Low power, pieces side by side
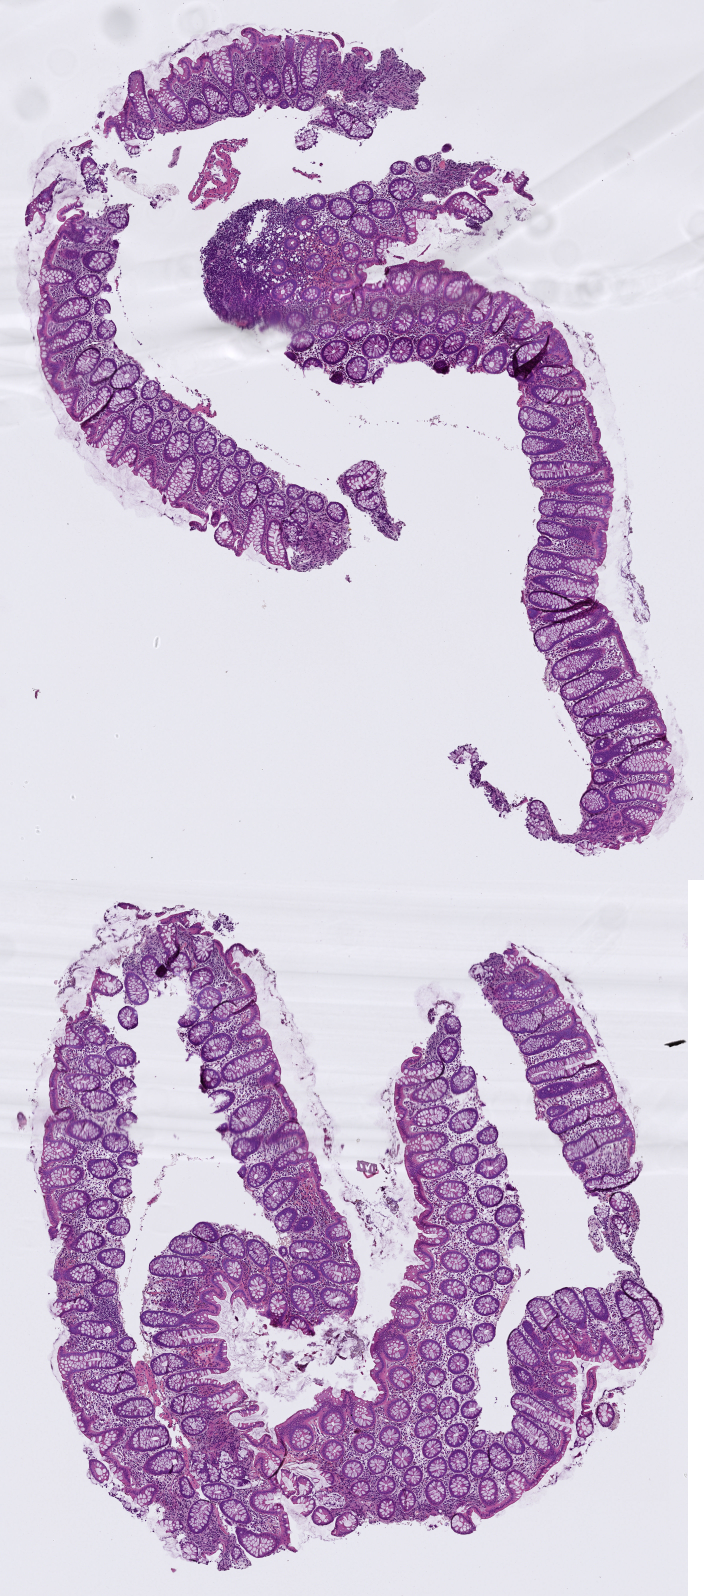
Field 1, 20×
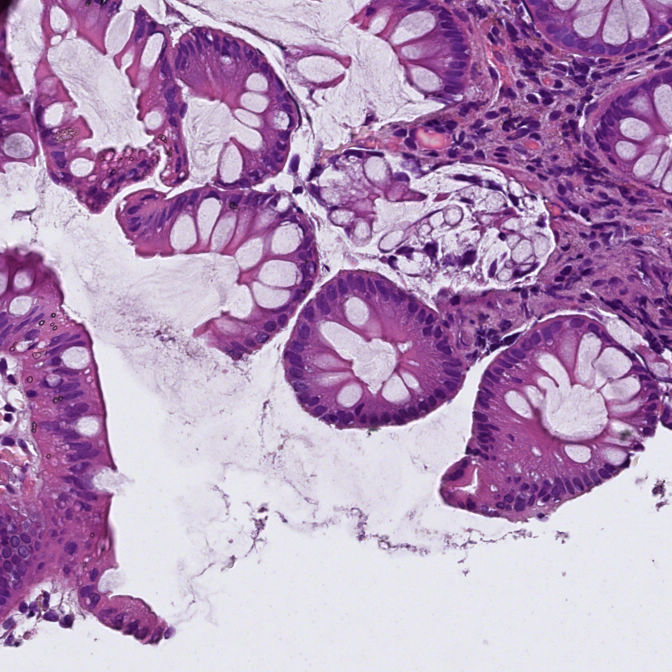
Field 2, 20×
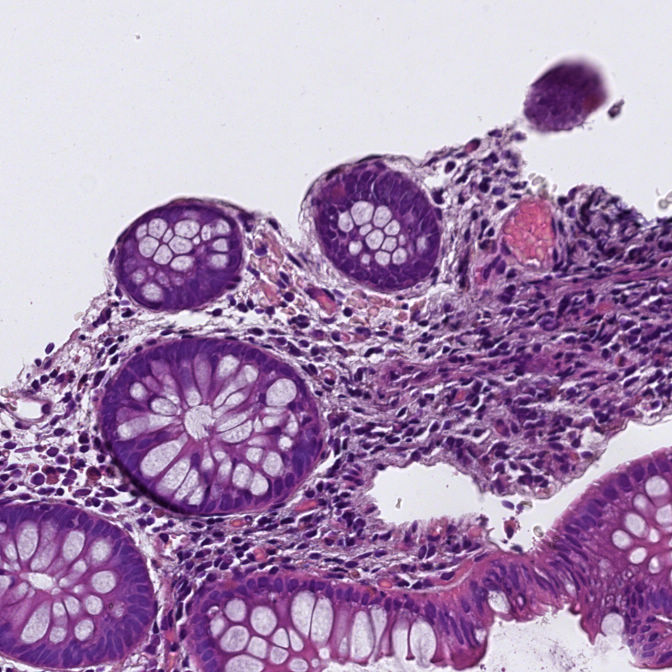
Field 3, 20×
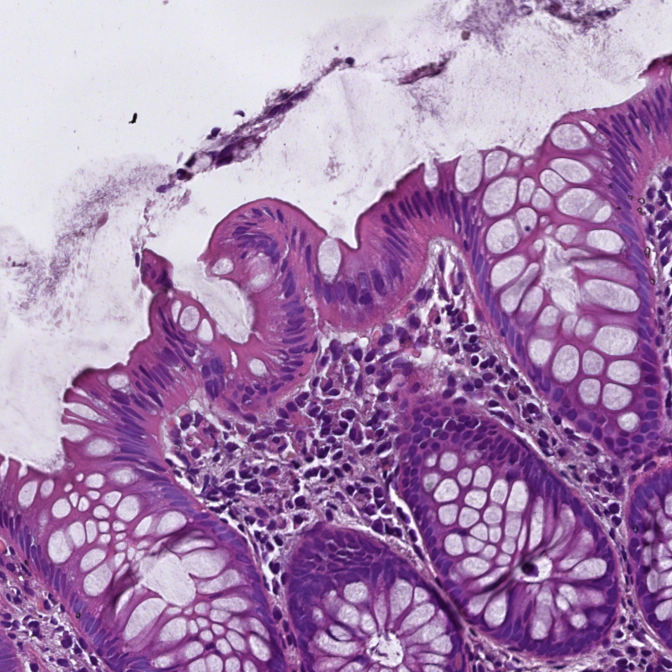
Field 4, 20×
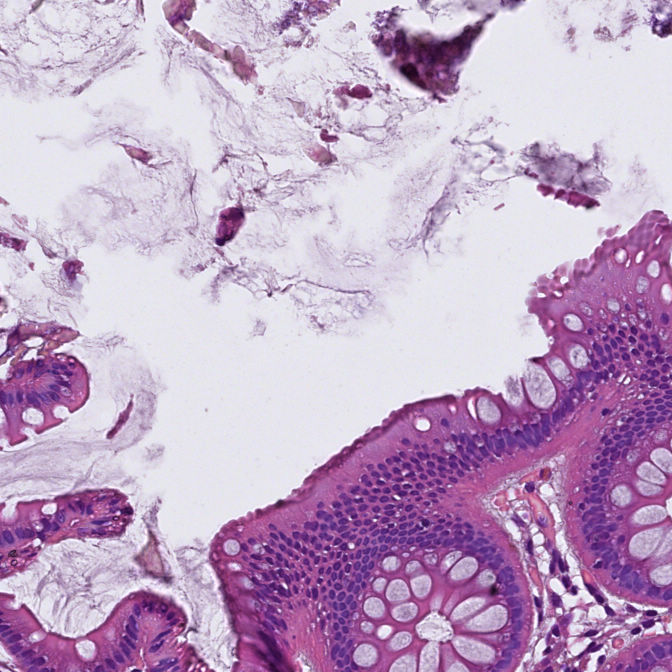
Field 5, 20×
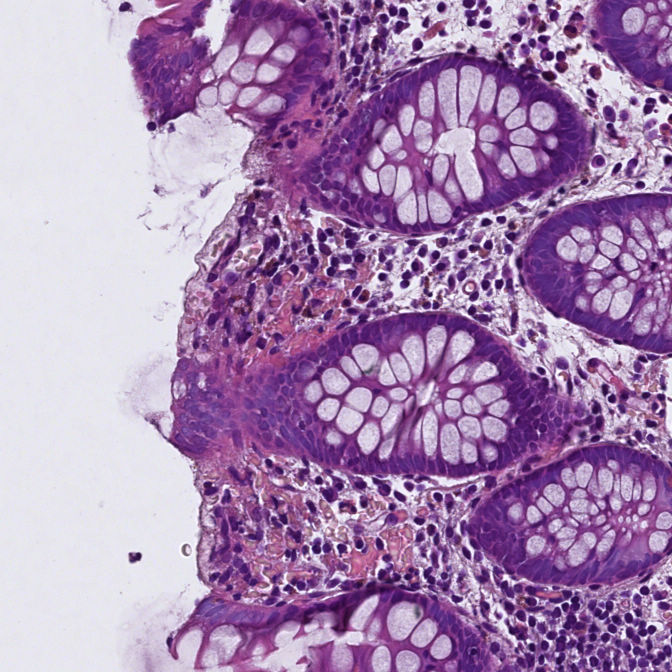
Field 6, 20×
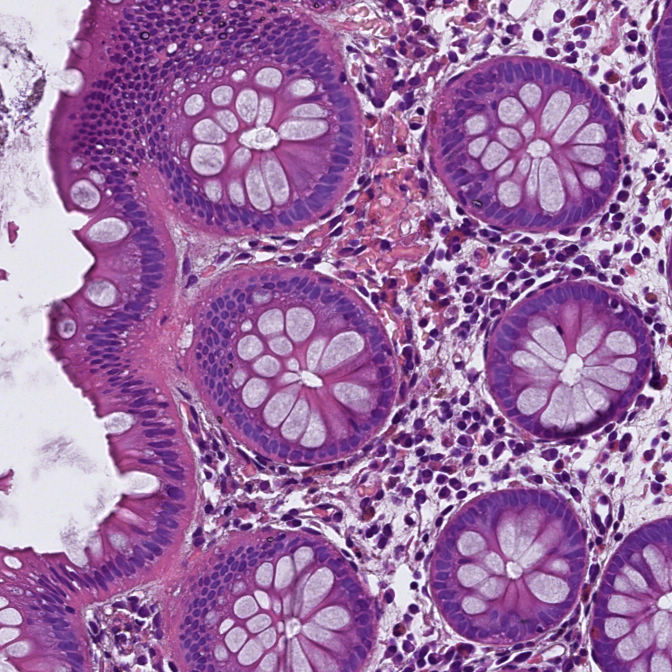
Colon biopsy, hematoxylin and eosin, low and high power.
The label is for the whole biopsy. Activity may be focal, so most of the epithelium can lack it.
No active colitis: no neutrophils within the epithelium.